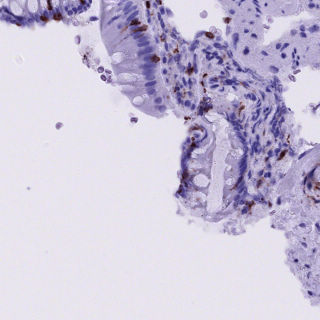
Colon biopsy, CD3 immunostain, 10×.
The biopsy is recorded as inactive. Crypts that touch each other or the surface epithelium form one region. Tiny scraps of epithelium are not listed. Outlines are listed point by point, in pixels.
Epithelium:
0,0 0,21 19,28 70,22 97,0 98,29 116,84 135,109 156,119 168,115 171,97 141,0
229,104 207,109 192,125 181,158 179,195 188,208 211,221 234,215 248,196 247,117
Epithelium makes up about 30% of the tissue, in 2 regions, 1 cut by the border.